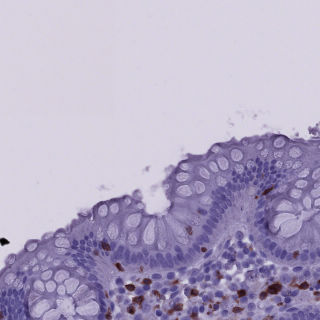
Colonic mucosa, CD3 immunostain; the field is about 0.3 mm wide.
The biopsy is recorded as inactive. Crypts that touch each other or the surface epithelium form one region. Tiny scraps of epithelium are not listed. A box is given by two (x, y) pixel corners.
Epithelium makes up about 70% of the tissue, in 2 regions, 2 cut by the border.
Epithelium:
(0, 133)-(319, 319)
(276, 305)-(319, 319)